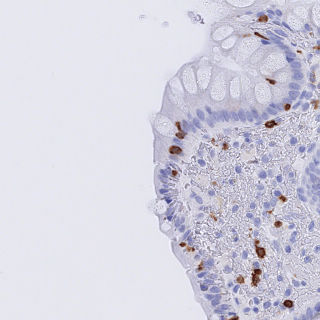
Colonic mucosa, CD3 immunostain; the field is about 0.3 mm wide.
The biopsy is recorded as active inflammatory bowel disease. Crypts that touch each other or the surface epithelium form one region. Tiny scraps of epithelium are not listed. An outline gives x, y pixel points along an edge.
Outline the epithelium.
319,0 253,0 245,6 209,0 221,7 208,46 166,83 150,124 158,228 170,239 207,319 241,318 219,261 181,197 185,161 199,137 225,126 262,125 297,103 306,73 293,43 319,42
319,147 308,161 304,168 304,172 301,178 301,189 303,192 303,199 318,214 319,214
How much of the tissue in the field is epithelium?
About 50%.